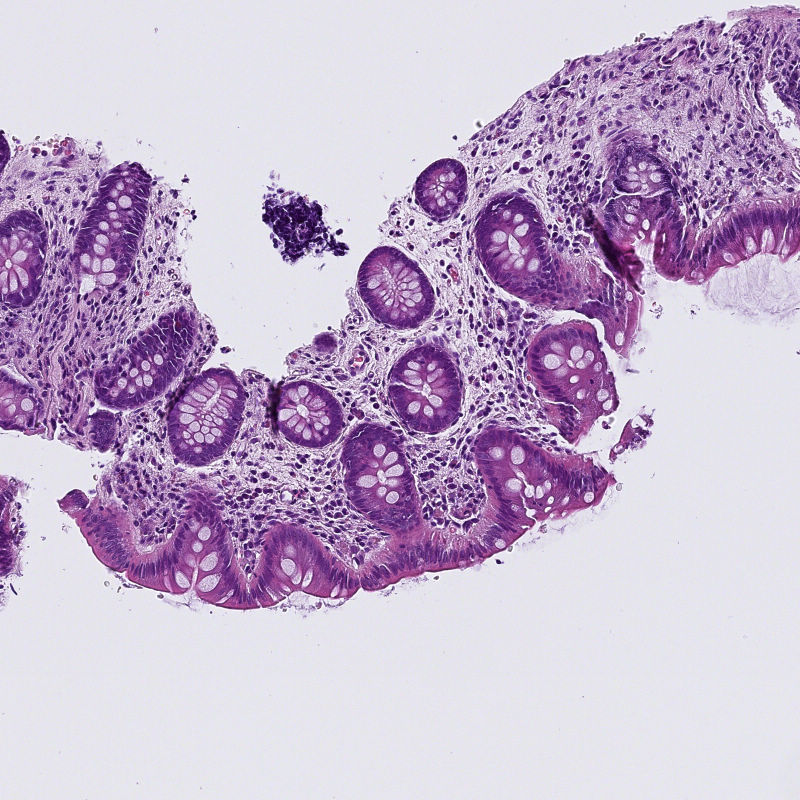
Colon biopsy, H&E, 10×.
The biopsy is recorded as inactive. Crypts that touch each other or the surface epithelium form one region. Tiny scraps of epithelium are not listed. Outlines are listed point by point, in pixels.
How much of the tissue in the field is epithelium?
About 40%.
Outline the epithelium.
17,210 0,224 0,301 24,308 41,290 49,236 34,212
137,162 111,171 80,224 70,258 76,277 94,283 87,292 89,304 109,299 127,279 139,252 153,181
380,246 360,266 360,295 382,323 403,331 417,328 433,312 434,289 416,262 392,246
453,159 441,159 431,164 414,186 418,205 438,220 451,217 468,195 467,172 460,162
799,196 743,205 698,233 681,212 668,164 646,144 629,142 619,152 612,197 595,227 607,273 555,253 541,213 516,193 497,194 481,211 476,247 498,286 536,305 597,318 618,352 629,345 639,317 636,288 645,266 637,248 653,248 664,276 694,284 757,255 788,260 799,252
0,369 0,427 7,431 27,432 44,416 45,404 32,385
195,317 180,308 165,313 141,332 120,359 97,372 93,392 98,401 116,410 130,410 159,397 181,372 199,333
226,368 210,368 189,378 167,406 166,427 172,451 188,466 199,468 222,457 243,423 248,395 237,376
279,388 270,401 270,421 290,442 314,450 338,438 344,414 328,390 310,380 294,381
313,338 312,346 320,352 333,352 338,347 338,342 336,338 330,333 318,333
426,344 398,361 390,373 389,395 410,427 434,434 457,420 464,385 448,352
574,319 545,325 534,337 528,357 529,370 548,402 550,421 570,441 586,434 620,403 596,329
0,477 0,575 10,576 17,561 10,522 11,503 18,490 11,481
616,480 591,458 563,458 513,431 491,428 474,450 489,504 468,535 445,535 421,517 403,442 383,426 366,424 343,447 344,484 358,510 386,532 385,546 352,567 303,528 281,524 266,538 249,578 237,565 219,501 208,488 188,495 175,533 152,551 138,548 115,505 105,506 78,489 60,504 97,558 135,583 174,595 194,593 218,607 267,607 294,591 346,600 359,588 379,591 425,572 470,568 508,549 537,522 596,506
99,410 91,418 90,440 94,448 105,452 109,449 116,434 117,423 111,413
651,432 647,429 643,429 638,424 633,427 631,425 631,421 629,420 624,426 618,442 610,449 609,458 612,462 616,458 617,454 623,452 628,448 632,450 641,448 646,443 645,439 651,434